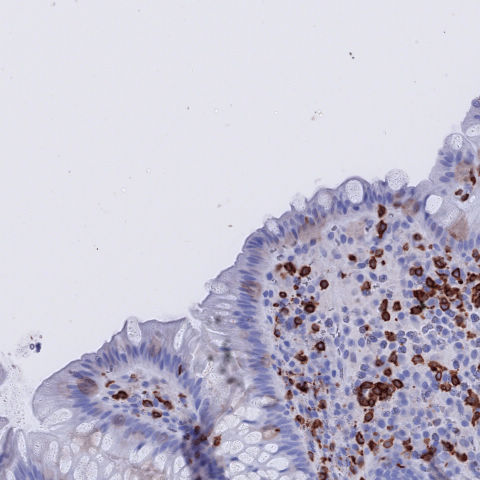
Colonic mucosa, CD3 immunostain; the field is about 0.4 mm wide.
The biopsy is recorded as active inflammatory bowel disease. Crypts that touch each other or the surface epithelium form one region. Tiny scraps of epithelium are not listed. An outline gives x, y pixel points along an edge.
Epithelium:
479,95 426,179 350,176 252,231 192,313 197,326 126,324 39,385 37,430 0,412 0,479 319,479 274,369 267,272 331,225 391,211 447,254 479,254; excluding 104,384 112,377 135,369 144,369 166,378 191,401 199,417 197,434 187,441 149,421 110,407 101,398
370,476 370,479 426,479 405,461 400,453 387,457 377,464
Epithelium makes up about 50% of the tissue, in 2 regions, 2 cut by the border.